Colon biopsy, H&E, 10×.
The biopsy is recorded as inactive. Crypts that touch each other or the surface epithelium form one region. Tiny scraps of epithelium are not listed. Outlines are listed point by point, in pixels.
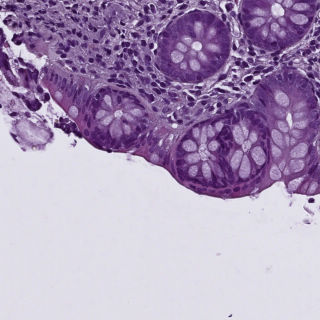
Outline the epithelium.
0,26 0,70 18,108 35,113 53,101 96,148 139,156 204,195 241,198 276,184 295,195 319,195 319,106 301,73 281,69 248,100 178,130 129,89 99,86 56,65 37,68 14,51
208,11 190,12 162,33 157,65 165,76 183,84 198,84 225,66 232,37 228,26
240,24 247,38 257,47 270,52 282,51 298,43 312,27 318,0 242,0
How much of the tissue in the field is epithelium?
About 55%.